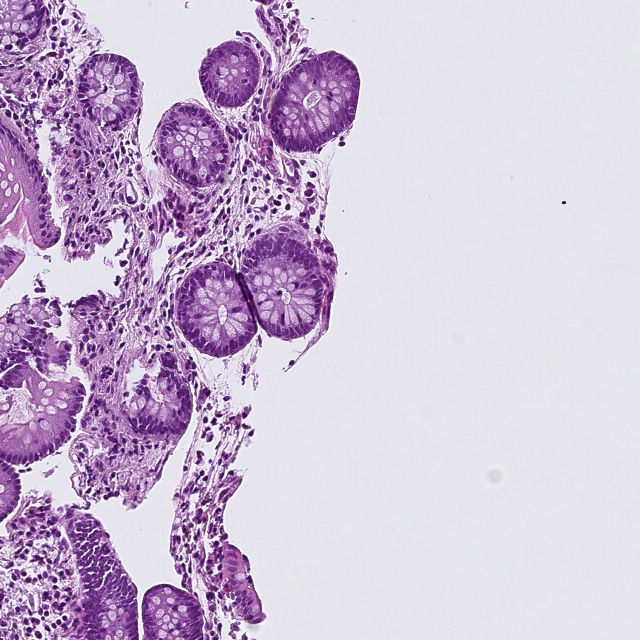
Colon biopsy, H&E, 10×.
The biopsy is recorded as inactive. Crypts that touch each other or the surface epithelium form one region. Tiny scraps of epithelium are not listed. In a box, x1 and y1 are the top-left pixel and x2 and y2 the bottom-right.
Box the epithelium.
x1=0 y1=115 x2=61 y2=249
x1=0 y1=0 x2=48 y2=52
x1=75 y1=53 x2=143 y2=130
x1=156 y1=104 x2=232 y2=189
x1=199 y1=41 x2=261 y2=109
x1=269 y1=51 x2=361 y2=153
x1=0 y1=245 x2=25 y2=289
x1=176 y1=224 x2=325 y2=358
x1=0 y1=313 x2=86 y2=524
x1=120 y1=367 x2=194 y2=443
x1=70 y1=536 x2=204 y2=639
x1=223 y1=544 x2=266 y2=625
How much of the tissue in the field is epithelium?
About 40%.